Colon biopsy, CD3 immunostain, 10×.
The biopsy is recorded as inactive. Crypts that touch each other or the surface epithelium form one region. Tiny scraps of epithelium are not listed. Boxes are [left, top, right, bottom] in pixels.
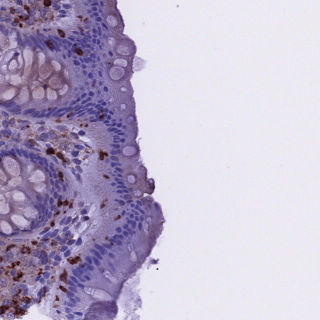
Epithelium:
[0, 0, 163, 319]
Epithelium makes up about 70% of the tissue, in 1 region, 1 cut by the border.